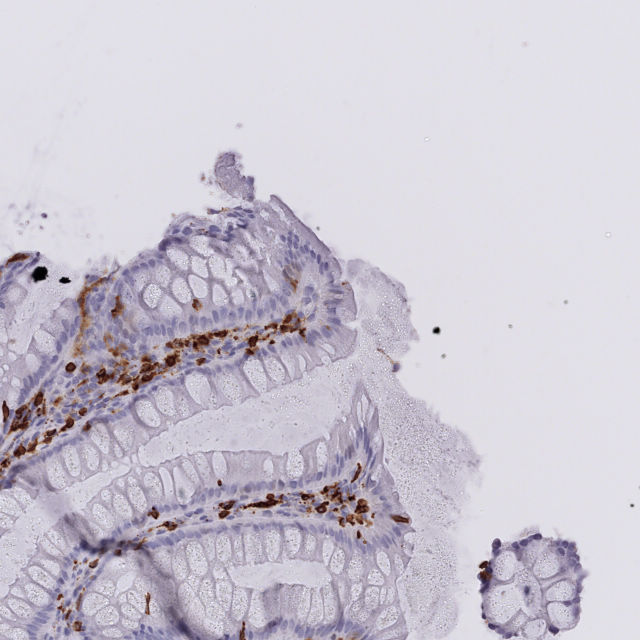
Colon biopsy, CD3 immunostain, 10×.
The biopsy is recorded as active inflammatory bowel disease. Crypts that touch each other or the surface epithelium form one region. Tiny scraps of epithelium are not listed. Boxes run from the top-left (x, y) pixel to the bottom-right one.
Epithelium:
(0, 196) to (421, 639)
(478, 531) to (587, 639)
Epithelium makes up about 70% of the tissue, in 2 regions, 2 cut by the border.